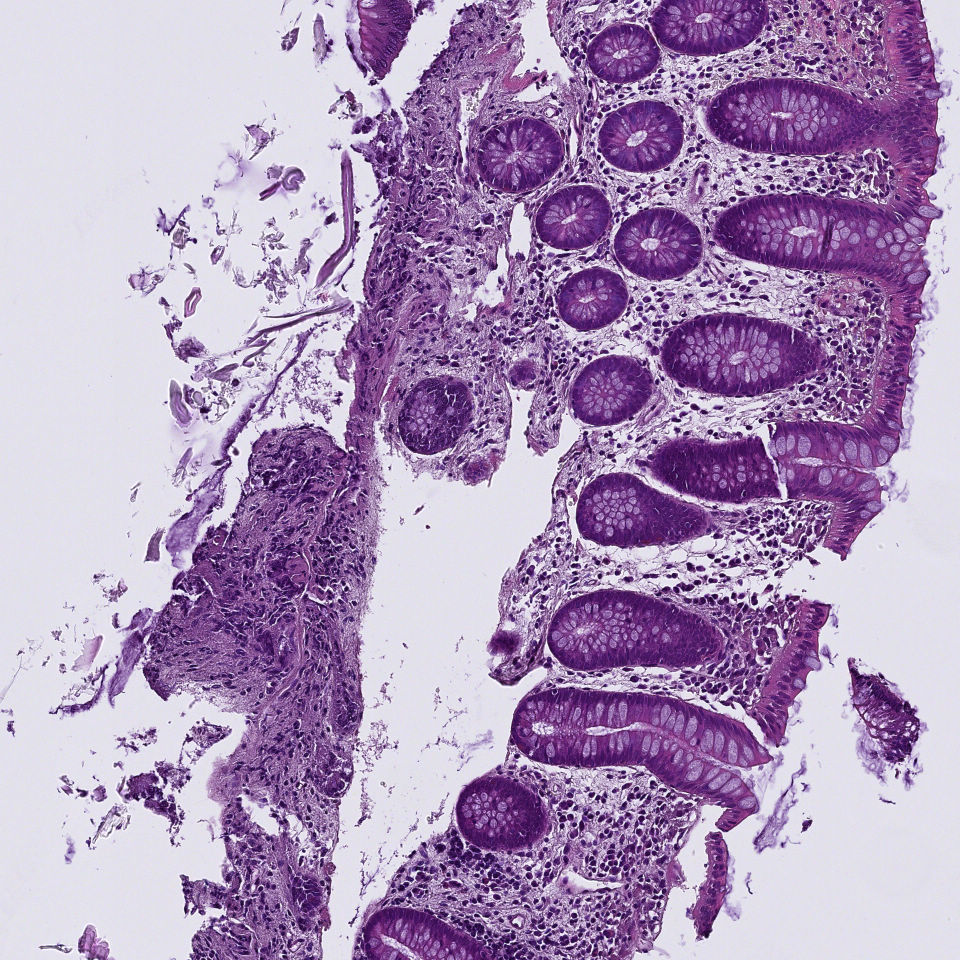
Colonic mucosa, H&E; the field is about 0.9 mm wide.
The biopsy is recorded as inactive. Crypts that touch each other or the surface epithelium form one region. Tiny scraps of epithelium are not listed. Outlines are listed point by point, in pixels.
Epithelium:
353,0 360,20 359,43 352,42 349,48 362,71 383,76 406,45 412,28 412,8 407,0
542,120 507,121 483,138 475,165 488,185 516,194 543,185 559,170 565,153 562,140
587,64 609,83 637,82 657,68 660,44 691,57 723,55 750,44 769,11 763,0 663,0 652,16 654,35 639,25 612,25 589,46
656,100 631,103 608,116 598,136 608,162 624,171 646,174 671,164 684,143 682,121 674,110
922,0 884,0 883,38 895,79 883,99 858,98 803,79 760,78 720,93 705,120 718,140 756,154 812,157 882,148 898,181 885,204 810,193 761,195 726,211 714,230 718,244 742,259 864,278 886,291 890,314 870,408 853,424 780,421 768,431 766,443 760,437 722,443 675,439 650,463 664,484 710,502 738,505 782,497 828,502 832,519 824,545 842,557 883,509 875,471 889,463 901,443 914,341 931,273 925,242 937,210 927,186 939,159 943,91
598,189 589,185 570,186 547,198 535,219 540,237 551,246 566,251 579,250 597,242 612,219 610,204
620,227 615,237 617,257 639,277 653,281 678,278 692,271 702,257 699,229 676,209 648,208
452,378 427,378 404,400 398,415 398,432 406,446 418,454 430,456 452,447 473,419 474,402 468,388
539,365 533,361 523,361 509,372 508,376 510,382 515,386 522,387 535,383 539,377
608,269 594,267 578,272 561,287 557,308 567,324 581,331 594,331 614,322 625,310 628,290 621,278
651,373 623,355 600,358 575,379 569,404 576,417 587,424 617,425 646,406 653,392
661,349 663,368 671,378 731,398 786,388 826,361 820,344 803,332 741,313 696,317 672,332
484,460 475,461 466,467 463,473 463,478 465,481 473,486 482,482 483,479 491,471 489,464
576,508 576,523 584,537 606,547 674,545 701,537 708,525 707,514 700,507 626,473 596,479 583,491
822,602 804,601 797,608 790,640 750,713 761,741 743,722 641,692 551,689 525,697 513,715 511,740 536,762 580,769 644,767 667,785 722,809 716,830 706,838 706,880 693,911 703,936 710,934 730,889 730,853 723,834 760,806 740,770 770,760 770,749 781,742 790,708 806,688 809,673 821,668 819,636 829,614
547,632 554,656 584,672 691,668 719,660 724,651 720,633 701,616 626,590 577,597 555,614
851,668 852,702 877,746 870,755 890,763 904,759 920,733 914,710 876,677
298,870 291,876 284,889 284,896 298,922 309,926 321,910 324,891 314,874
461,792 457,823 462,834 479,847 507,852 536,843 547,829 548,816 540,799 508,778 483,777
362,929 369,959 493,959 483,945 420,910 389,907
Epithelium makes up about 30% of the tissue, in 20 regions, 4 cut by the border.